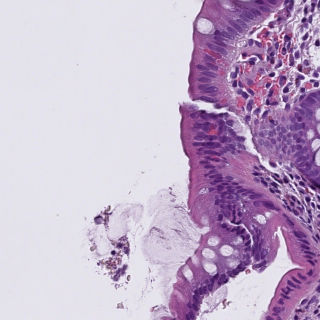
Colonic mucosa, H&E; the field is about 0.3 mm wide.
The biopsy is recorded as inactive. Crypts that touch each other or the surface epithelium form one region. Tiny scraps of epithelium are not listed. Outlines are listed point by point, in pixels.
Epithelium:
205,0 192,27 187,78 191,102 180,112 189,165 188,210 200,235 197,248 176,274 159,319 196,319 203,302 251,265 263,269 272,263 281,239 293,266 260,319 289,319 318,279 319,249 307,230 253,181 249,165 254,156 228,115 228,72 237,45 284,0
319,89 291,110 265,116 252,131 252,144 262,158 290,164 319,192
Epithelium makes up about 55% of the tissue, in 2 regions, 2 cut by the border.